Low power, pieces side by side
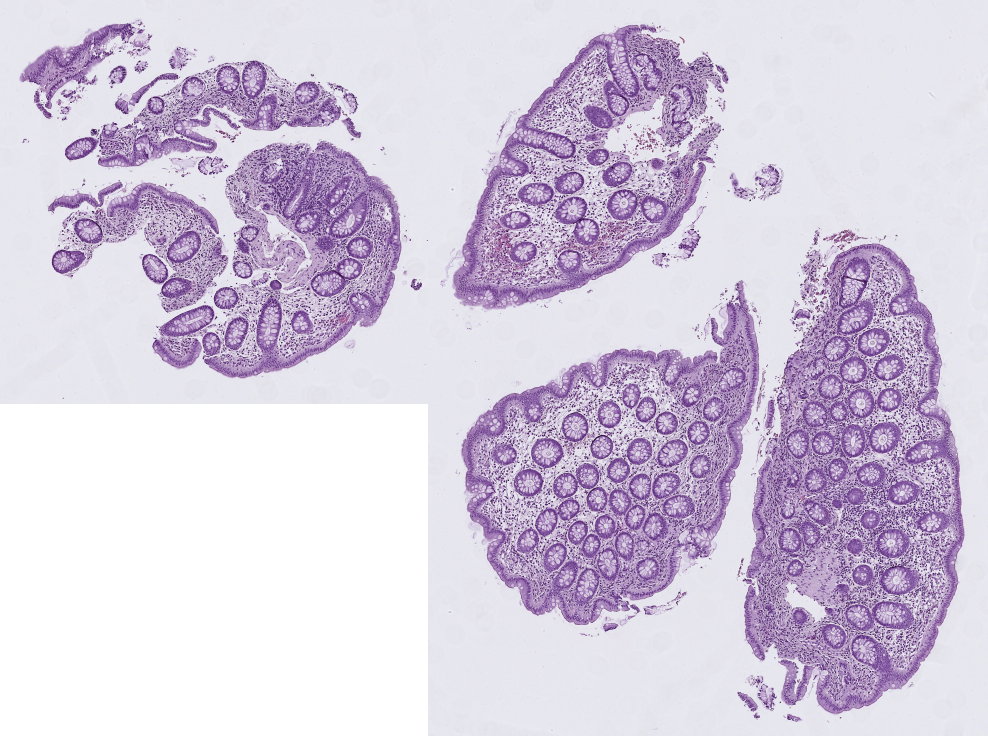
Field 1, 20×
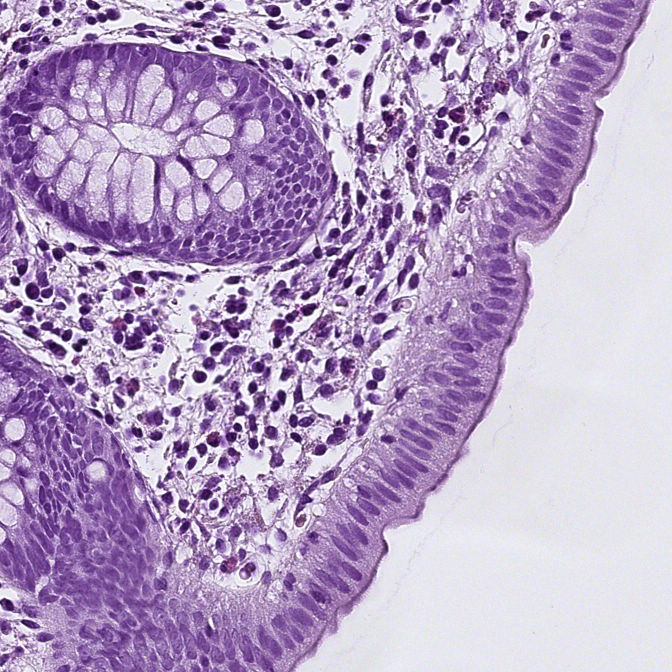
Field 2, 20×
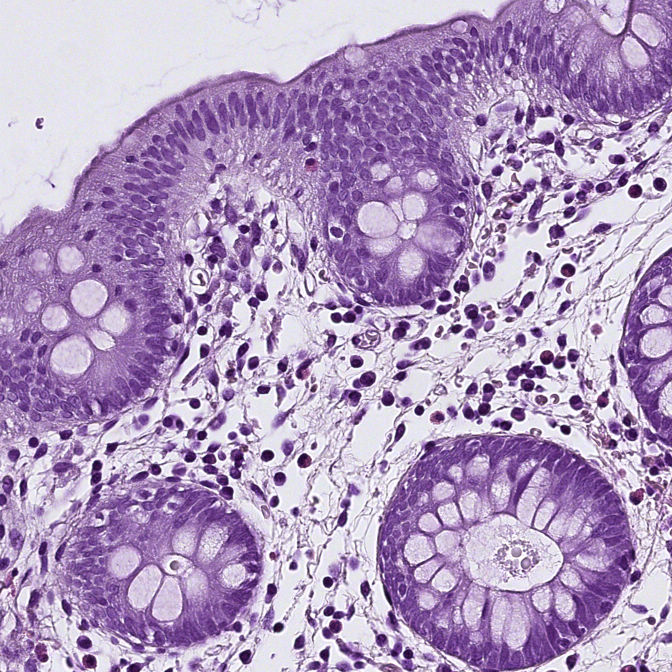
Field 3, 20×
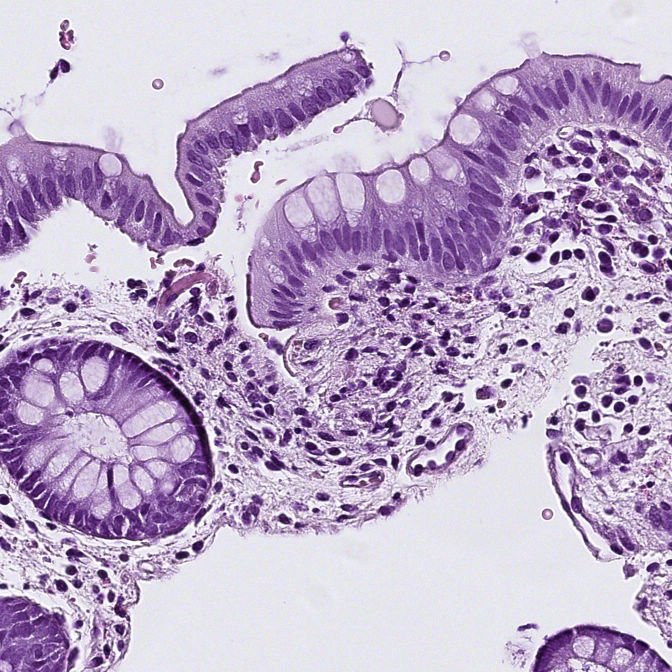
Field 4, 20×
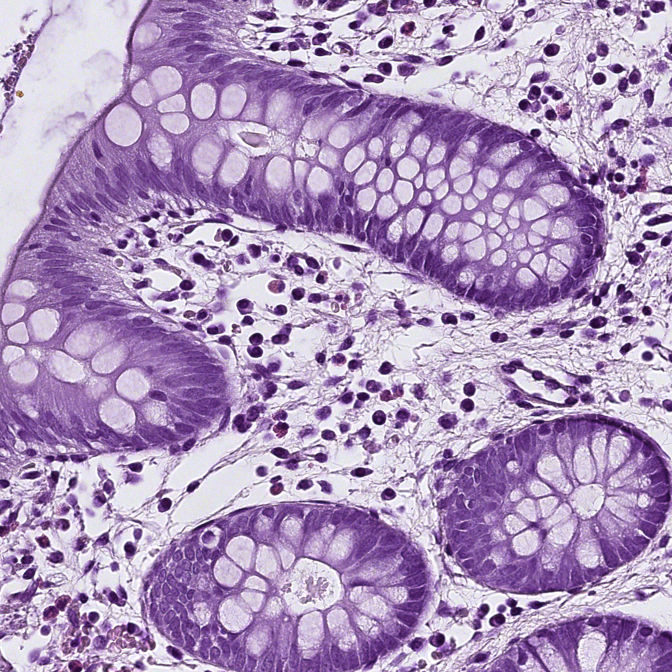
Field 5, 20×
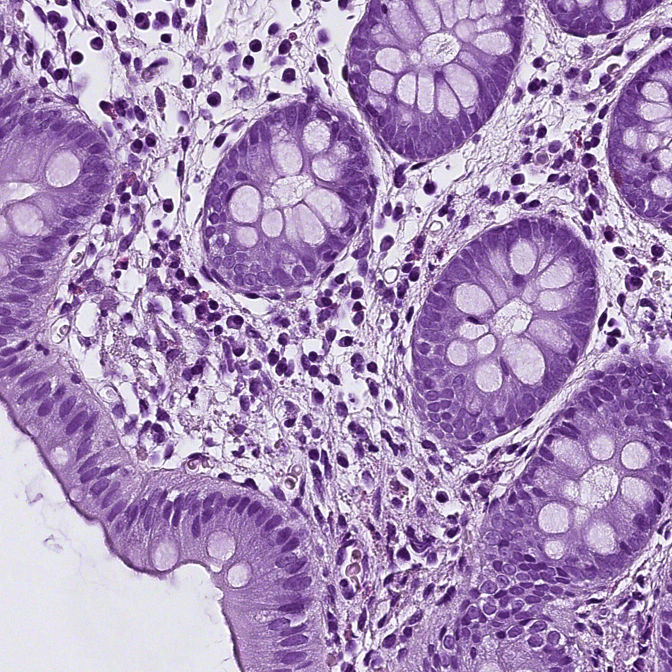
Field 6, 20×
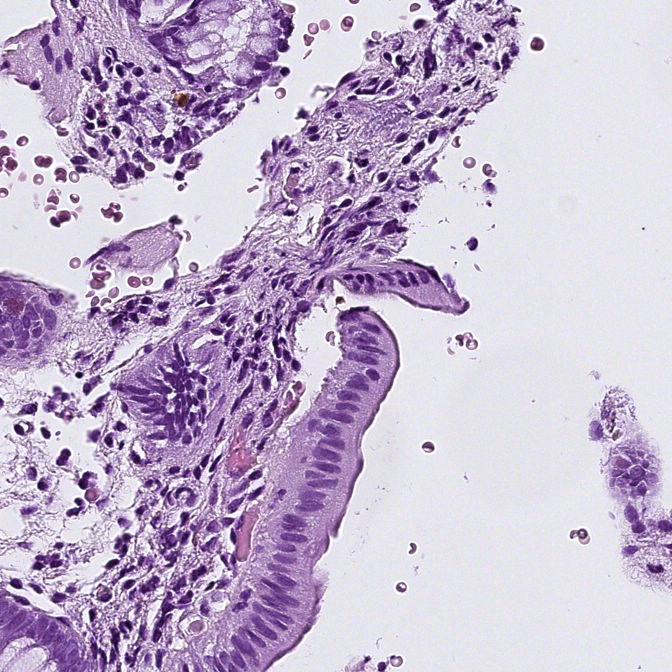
Endoscopic colon biopsy, H&E.
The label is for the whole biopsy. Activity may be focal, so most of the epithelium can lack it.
Colonic mucosa without active inflammation.